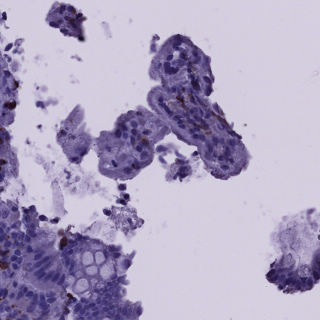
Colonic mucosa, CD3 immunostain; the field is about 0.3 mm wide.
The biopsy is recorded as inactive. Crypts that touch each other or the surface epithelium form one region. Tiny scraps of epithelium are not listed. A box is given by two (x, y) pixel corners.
Epithelium:
(19, 206)-(142, 319)
(266, 249)-(319, 294)
Epithelium makes up about 20% of the tissue, in 2 regions, 2 cut by the border.